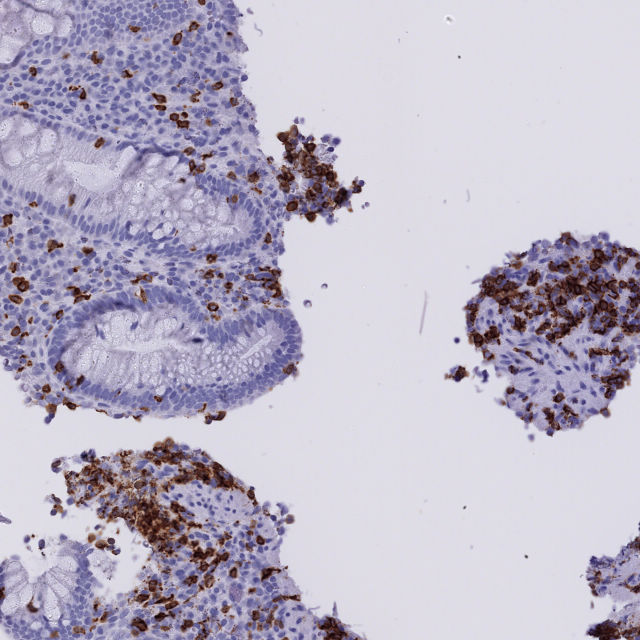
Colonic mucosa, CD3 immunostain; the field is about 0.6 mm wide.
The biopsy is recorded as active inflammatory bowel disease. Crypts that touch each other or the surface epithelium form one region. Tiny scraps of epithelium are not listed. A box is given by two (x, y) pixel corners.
Epithelium makes up about 30% of the tissue, in 4 regions, 3 cut by the border.
Epithelium:
(0, 107)-(266, 262)
(0, 0)-(194, 72)
(48, 285)-(303, 418)
(0, 540)-(98, 639)